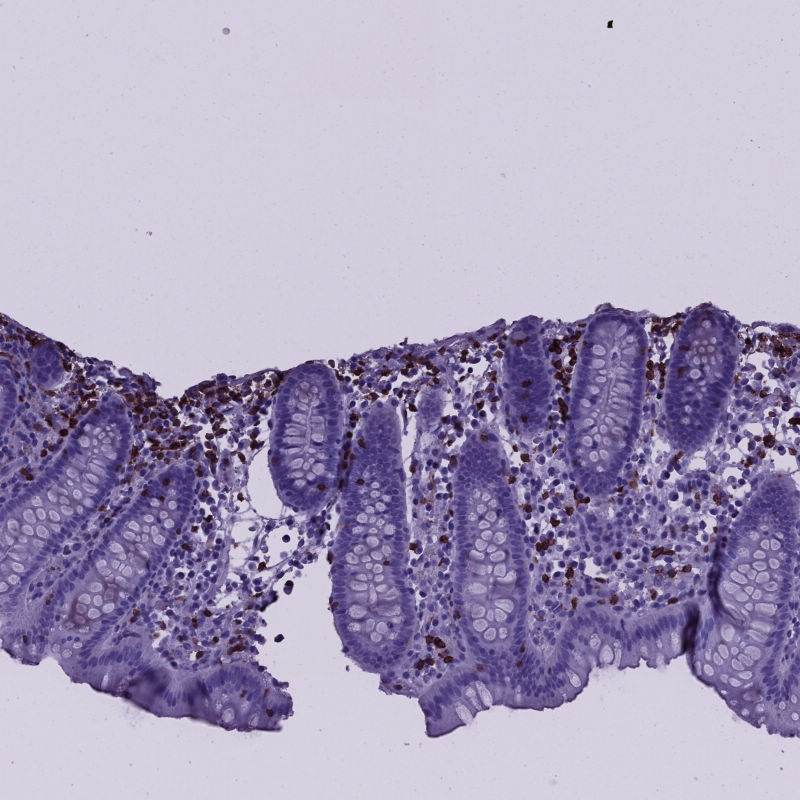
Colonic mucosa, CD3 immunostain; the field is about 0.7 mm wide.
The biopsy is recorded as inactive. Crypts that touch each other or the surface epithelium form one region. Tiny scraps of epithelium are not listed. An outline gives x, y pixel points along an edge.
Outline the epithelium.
(0, 370) (0, 437) (13, 418) (17, 404) (16, 387) (11, 378)
(41, 342) (34, 347) (31, 353) (30, 372) (36, 384) (41, 387) (52, 388) (60, 382) (63, 371) (63, 358) (61, 351) (55, 344)
(316, 362) (286, 375) (274, 407) (268, 457) (277, 493) (304, 512) (326, 503) (343, 467) (341, 395) (331, 371)
(535, 317) (521, 320) (513, 329) (504, 359) (505, 424) (525, 437) (544, 427) (551, 392) (543, 327)
(617, 310) (588, 325) (567, 416) (571, 469) (577, 487) (592, 497) (606, 497) (633, 449) (645, 396) (647, 338) (635, 318)
(707, 307) (695, 309) (677, 331) (668, 370) (663, 430) (671, 447) (682, 452) (710, 441) (725, 412) (738, 359) (734, 324)
(96, 407) (56, 460) (0, 508) (4, 649) (25, 664) (53, 657) (74, 682) (158, 717) (240, 732) (276, 731) (291, 712) (291, 699) (250, 668) (232, 664) (183, 676) (159, 659) (145, 637) (107, 644) (188, 520) (195, 487) (191, 470) (173, 466) (151, 480) (78, 566) (46, 597) (27, 603) (31, 581) (107, 498) (126, 461) (131, 433) (123, 406) (111, 401)
(383, 403) (365, 415) (350, 453) (329, 558) (329, 606) (343, 649) (375, 673) (400, 665) (416, 629) (400, 421)
(437, 386) (426, 390) (419, 402) (418, 419) (426, 425) (432, 425) (440, 418) (445, 405) (444, 393)
(463, 445) (453, 478) (453, 604) (473, 665) (422, 695) (429, 736) (447, 735) (496, 706) (557, 708) (598, 669) (657, 667) (683, 657) (739, 718) (799, 739) (799, 641) (788, 667) (781, 666) (799, 546) (791, 478) (767, 476) (714, 551) (707, 610) (690, 601) (627, 619) (585, 607) (544, 654) (529, 637) (525, 527) (502, 444) (482, 431)
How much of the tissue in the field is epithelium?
About 50%.